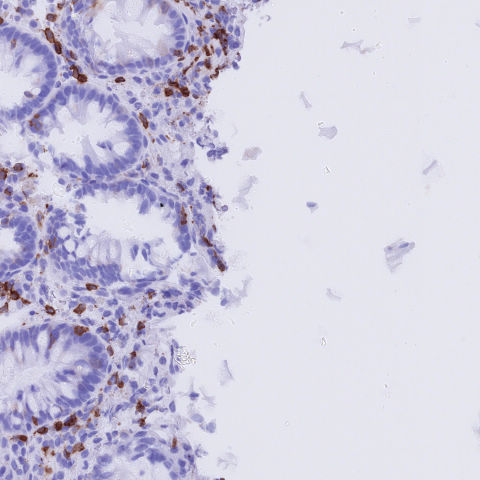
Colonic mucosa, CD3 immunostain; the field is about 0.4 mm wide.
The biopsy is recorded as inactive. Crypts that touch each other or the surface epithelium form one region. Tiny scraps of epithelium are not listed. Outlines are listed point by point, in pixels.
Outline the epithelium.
(0, 26) (0, 59) (8, 60) (8, 69) (19, 73) (33, 62) (26, 72) (31, 88) (19, 103) (0, 104) (0, 139) (16, 124) (38, 167) (71, 185) (73, 206) (57, 207) (46, 224) (54, 269) (78, 284) (135, 293) (167, 281) (192, 251) (195, 235) (180, 201) (119, 178) (144, 150) (139, 122) (118, 97) (88, 84) (70, 83) (53, 94) (58, 65) (49, 47) (14, 26); excluding (82, 200) (85, 197) (95, 199) (98, 195) (101, 196) (104, 202) (107, 202) (110, 198) (118, 201) (131, 199) (137, 203) (136, 208) (139, 215) (149, 214) (152, 208) (161, 211) (160, 218) (171, 226) (171, 236) (177, 245) (179, 253) (170, 256) (167, 252) (163, 255) (155, 249) (164, 243) (162, 237) (150, 240) (132, 238) (126, 245) (128, 257) (134, 260) (141, 254) (154, 270) (142, 272) (137, 267) (132, 274) (125, 272) (121, 258) (123, 243) (105, 231) (97, 234) (91, 232) (90, 228) (86, 226) (87, 208); excluding (95, 104) (96, 111) (98, 113) (106, 112) (106, 115) (101, 121) (105, 126) (111, 122) (121, 126) (119, 130) (116, 129) (107, 138) (98, 140) (95, 143) (95, 145) (103, 151) (103, 155) (99, 156) (96, 153) (87, 135) (84, 136) (80, 142) (82, 152) (78, 156) (80, 159) (79, 162) (73, 157) (73, 155) (65, 152) (57, 153) (55, 147) (48, 143) (46, 139) (50, 136) (53, 129) (57, 129) (60, 133) (64, 131) (63, 123) (58, 117) (59, 112) (65, 108) (72, 121) (76, 121) (83, 125) (90, 118) (88, 112) (89, 106) (91, 104)
(61, 22) (64, 35) (86, 66) (92, 71) (105, 72) (111, 76) (169, 65) (183, 56) (187, 44) (187, 28) (183, 18) (167, 0) (139, 0) (141, 6) (136, 20) (140, 24) (143, 23) (148, 13) (154, 10) (155, 25) (163, 25) (167, 29) (155, 43) (146, 39) (141, 44) (132, 43) (122, 36) (120, 42) (109, 47) (110, 42) (104, 41) (94, 29) (94, 22) (108, 2) (115, 3) (112, 18) (117, 20) (126, 17) (129, 0) (69, 0)
(0, 208) (0, 234) (4, 229) (9, 230) (17, 247) (10, 249) (0, 247) (0, 280) (13, 275) (31, 262) (37, 249) (38, 238) (35, 222) (31, 217)
(102, 342) (69, 323) (43, 322) (1, 332) (0, 370) (11, 363) (17, 372) (35, 367) (45, 372) (11, 393) (0, 378) (0, 429) (29, 431) (81, 406) (108, 368)
(182, 478) (181, 466) (163, 450) (156, 447) (154, 440) (141, 431) (134, 432) (128, 438) (122, 439) (99, 457) (90, 476) (90, 479) (125, 479) (126, 475) (117, 466) (117, 461) (124, 459) (128, 463) (145, 461) (154, 468) (162, 467) (166, 471) (168, 479)
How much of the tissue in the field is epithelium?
About 40%.